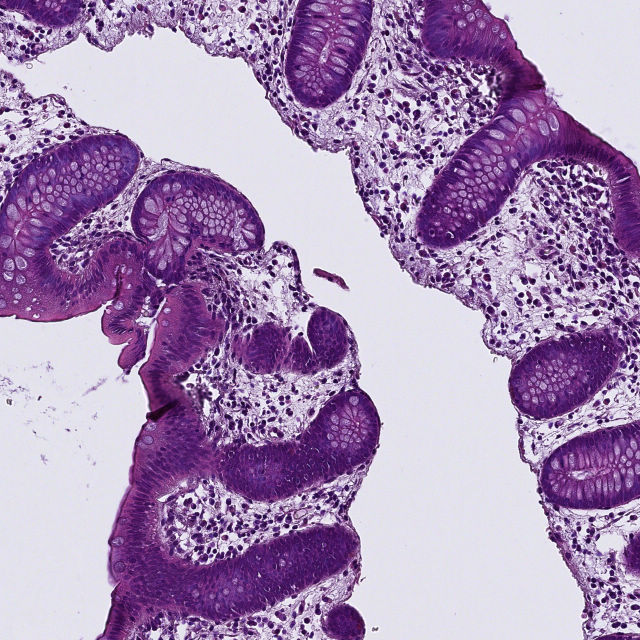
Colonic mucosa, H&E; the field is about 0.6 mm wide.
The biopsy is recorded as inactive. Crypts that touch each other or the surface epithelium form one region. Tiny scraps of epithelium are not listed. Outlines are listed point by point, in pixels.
Epithelium:
0,0 0,5 8,10 23,13 35,22 55,29 70,26 83,5 83,0
374,0 300,0 285,73 302,105 320,110 350,89 368,50
423,0 421,37 434,57 487,65 502,77 493,120 460,148 426,193 416,219 423,242 438,250 460,245 500,212 534,163 568,159 606,176 614,234 639,259 639,172 634,163 559,111 508,25 482,0
100,134 32,161 0,211 0,317 52,323 101,309 104,333 121,347 118,364 127,373 139,369 149,412 108,541 115,588 97,639 128,639 155,609 214,621 266,610 341,572 359,544 341,526 322,525 235,558 187,563 170,556 161,541 167,494 184,481 213,477 258,502 284,500 367,462 382,426 369,397 352,389 332,398 295,441 211,447 179,375 217,342 221,326 189,279 188,259 197,247 235,256 256,251 265,228 229,184 171,171 154,179 135,203 136,242 106,244 78,273 61,269 52,244 112,202 140,165 140,150 130,139
346,325 338,314 327,308 313,314 304,337 294,337 284,328 265,324 245,344 244,363 250,371 260,375 307,376 338,365 347,353
621,346 605,330 589,330 537,346 509,378 515,406 525,415 546,420 585,405 611,378
639,420 579,435 556,449 541,470 540,484 548,500 572,510 604,511 639,499
336,606 328,614 325,628 330,636 336,639 357,639 364,632 365,625 358,611 347,604
639,533 631,541 624,552 625,567 630,573 639,577
Epithelium makes up about 45% of the tissue, in 9 regions, 7 cut by the border.